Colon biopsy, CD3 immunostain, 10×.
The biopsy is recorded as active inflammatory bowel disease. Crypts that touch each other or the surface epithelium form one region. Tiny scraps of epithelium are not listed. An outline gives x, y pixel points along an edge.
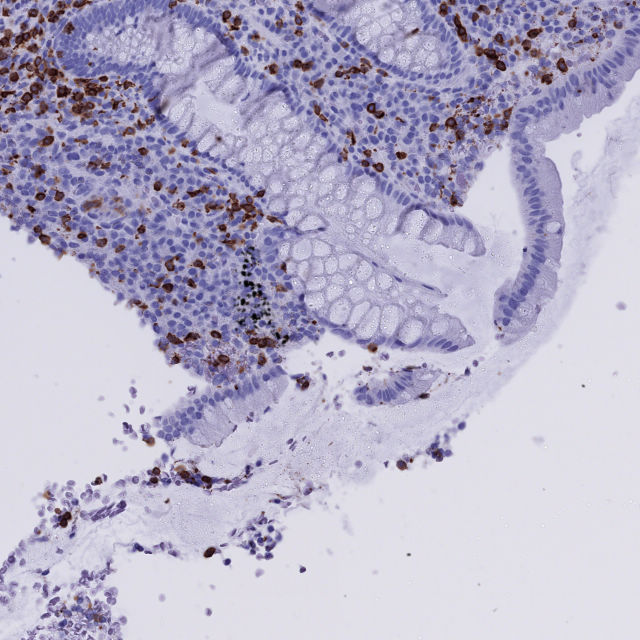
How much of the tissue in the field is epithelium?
About 35%.
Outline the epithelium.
63,27 56,55 70,75 134,81 175,142 265,204 264,261 299,311 368,350 452,355 473,345 440,306 459,279 443,271 436,287 410,276 387,245 417,224 424,249 478,258 486,246 475,225 352,160 209,14 178,0 116,0
301,0 385,71 429,89 469,87 468,54 424,0
639,18 605,52 542,88 515,111 508,136 509,176 524,247 516,275 494,294 492,322 504,347 516,345 536,327 560,287 567,233 564,183 548,146 616,104 639,72
290,374 275,366 231,387 209,388 190,396 155,421 157,435 170,447 181,441 193,447 220,443 242,420 278,402 289,386
444,372 433,361 411,361 385,379 362,382 353,390 353,398 363,407 407,407 423,400